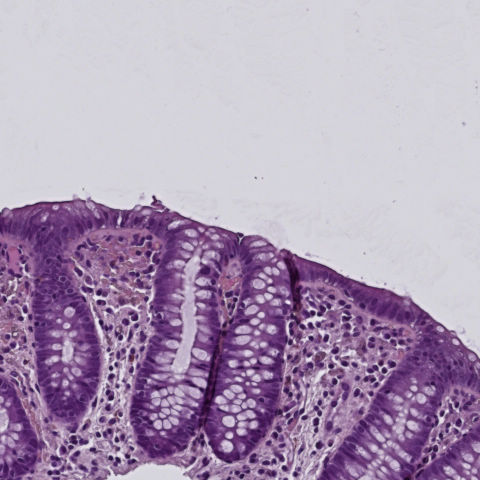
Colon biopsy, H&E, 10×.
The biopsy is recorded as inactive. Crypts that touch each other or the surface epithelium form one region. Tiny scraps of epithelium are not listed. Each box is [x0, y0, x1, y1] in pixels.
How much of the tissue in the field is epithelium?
About 60%.
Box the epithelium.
[0, 198, 479, 479]
[0, 375, 42, 479]